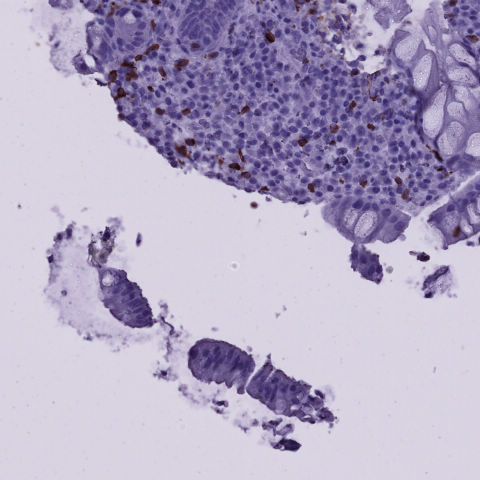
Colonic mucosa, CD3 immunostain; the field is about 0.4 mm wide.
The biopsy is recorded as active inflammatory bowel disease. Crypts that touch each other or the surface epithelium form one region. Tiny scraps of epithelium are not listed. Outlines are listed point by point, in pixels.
Epithelium:
146,16 131,5 121,5 97,17 86,32 85,53 77,59 76,69 83,74 97,73 119,56 139,51 148,35
180,39 195,54 212,51 245,0 188,0 177,25
365,0 382,28 399,25 388,52 412,100 410,112 421,142 448,168 473,173 479,168 479,155 468,148 470,139 479,134 479,56 463,21 440,14 433,3 420,23 427,39 421,39 406,60 397,49 412,34 408,0
330,199 322,215 353,243 351,269 366,281 381,284 384,268 379,255 369,250 368,246 376,242 390,244 401,240 409,225 408,217 395,208 353,197
479,177 430,216 429,223 444,242 455,243 479,233
101,265 97,269 98,286 105,306 129,327 148,327 152,323 152,311 135,284 124,272
188,353 188,367 203,380 228,386 237,384 240,391 247,392 272,411 309,422 332,420 321,393 311,394 306,384 285,375 270,363 257,369 250,355 229,343 204,339
Epithelium makes up about 30% of the tissue, in 7 regions, 3 cut by the border.